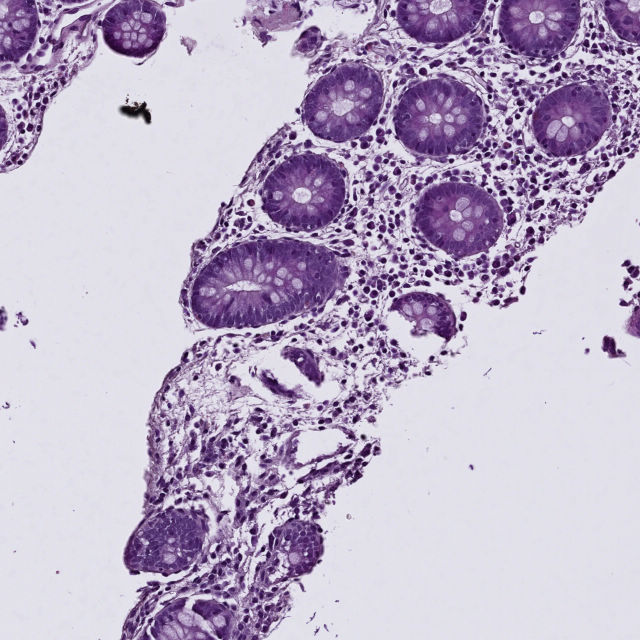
Colon biopsy, H&E, 10×.
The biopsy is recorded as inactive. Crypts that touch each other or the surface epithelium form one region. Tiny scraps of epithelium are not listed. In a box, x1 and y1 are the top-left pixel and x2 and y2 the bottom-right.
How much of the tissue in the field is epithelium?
About 30%.
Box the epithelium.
x1=0 y1=0 x2=40 y2=63
x1=103 y1=0 x2=165 y2=59
x1=303 y1=65 x2=385 y2=144
x1=393 y1=79 x2=484 y2=158
x1=397 y1=0 x2=488 y2=45
x1=498 y1=0 x2=582 y2=56
x1=532 y1=84 x2=611 y2=157
x1=603 y1=0 x2=639 y2=44
x1=191 y1=239 x2=347 y2=330
x1=262 y1=153 x2=347 y2=232
x1=415 y1=183 x2=504 y2=257
x1=284 y1=348 x2=321 y2=384
x1=391 y1=291 x2=457 y2=340
x1=124 y1=511 x2=206 y2=576
x1=139 y1=599 x2=234 y2=639
x1=267 y1=521 x2=325 y2=576